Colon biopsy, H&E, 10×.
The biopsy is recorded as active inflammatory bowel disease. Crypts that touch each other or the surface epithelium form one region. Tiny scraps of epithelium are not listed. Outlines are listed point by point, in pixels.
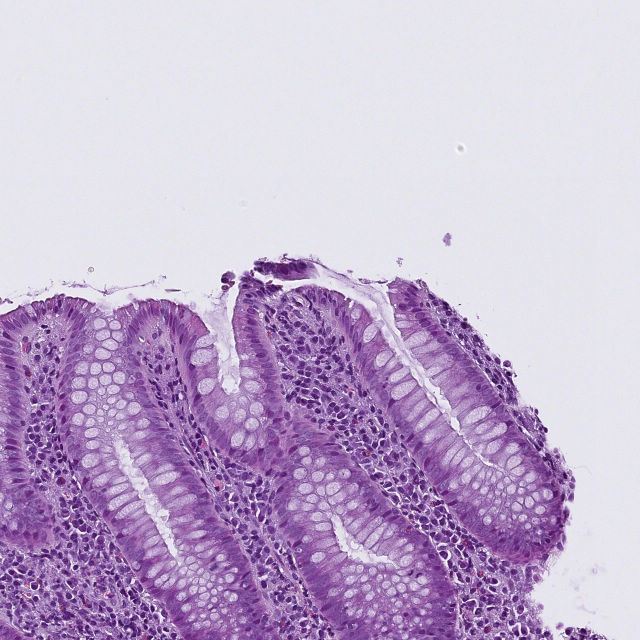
Epithelium:
(0, 316) (0, 540) (26, 549) (52, 533) (53, 509) (24, 458) (21, 343) (55, 325) (66, 341) (57, 403) (72, 467) (184, 639) (282, 639) (248, 560) (149, 393) (141, 345) (165, 337) (211, 440) (274, 477) (278, 526) (339, 638) (459, 639) (455, 591) (428, 538) (334, 437) (285, 410) (262, 323) (277, 288) (263, 279) (307, 279) (312, 262) (260, 263) (242, 278) (231, 320) (236, 392) (222, 385) (205, 323) (180, 303) (136, 299) (108, 315) (58, 294); excluding (334, 519) (340, 521) (342, 527) (348, 534) (348, 539) (361, 546) (367, 552) (370, 559) (369, 562) (365, 563) (359, 559) (354, 559) (342, 549) (336, 534); excluding (109, 433) (116, 432) (128, 449) (133, 467) (146, 480) (148, 488) (155, 497) (160, 508) (167, 512) (167, 522) (171, 530) (173, 544) (176, 549) (175, 555) (171, 553) (158, 525) (148, 511) (145, 501) (125, 472) (121, 458) (115, 446) (114, 439) (111, 437) (107, 437)
(305, 286) (303, 299) (345, 334) (363, 378) (461, 523) (514, 563) (548, 554) (565, 526) (562, 490) (483, 373) (432, 316) (418, 285) (407, 279) (389, 285) (394, 325) (458, 429) (366, 307) (332, 289)
Epithelium makes up about 60% of the tissue, in 2 regions, 1 cut by the border.